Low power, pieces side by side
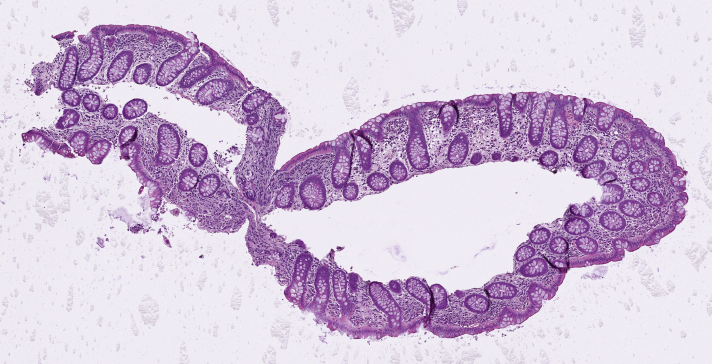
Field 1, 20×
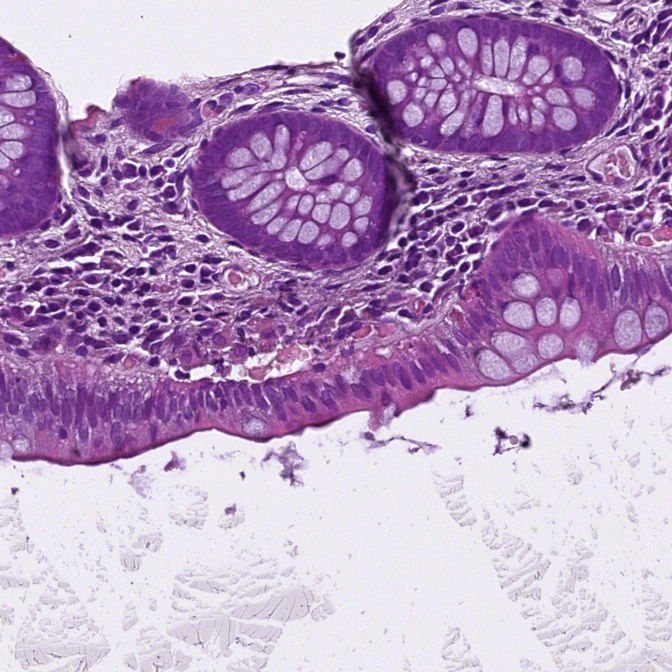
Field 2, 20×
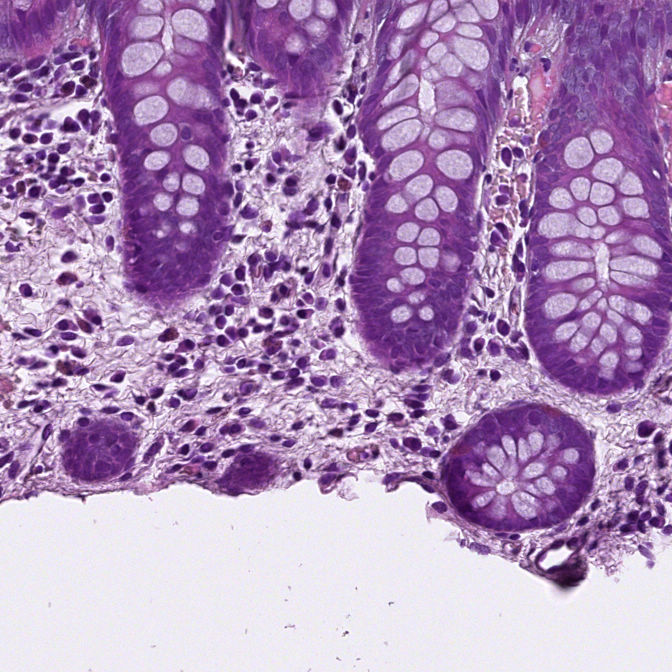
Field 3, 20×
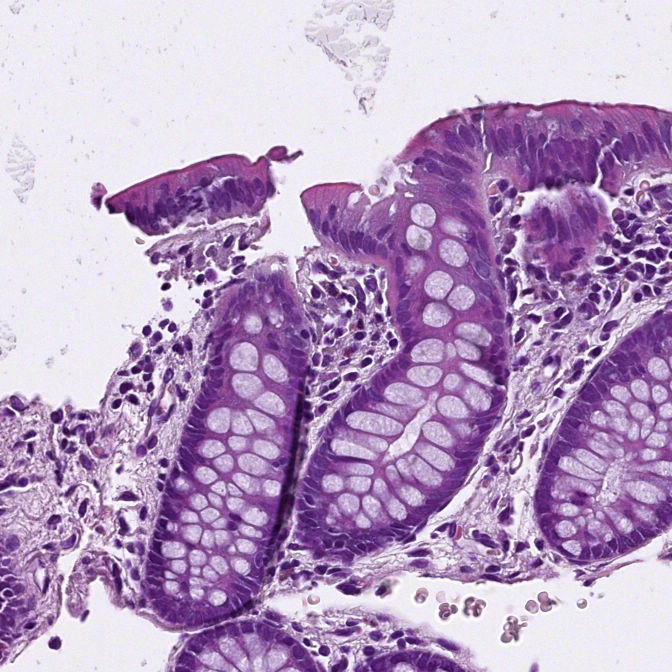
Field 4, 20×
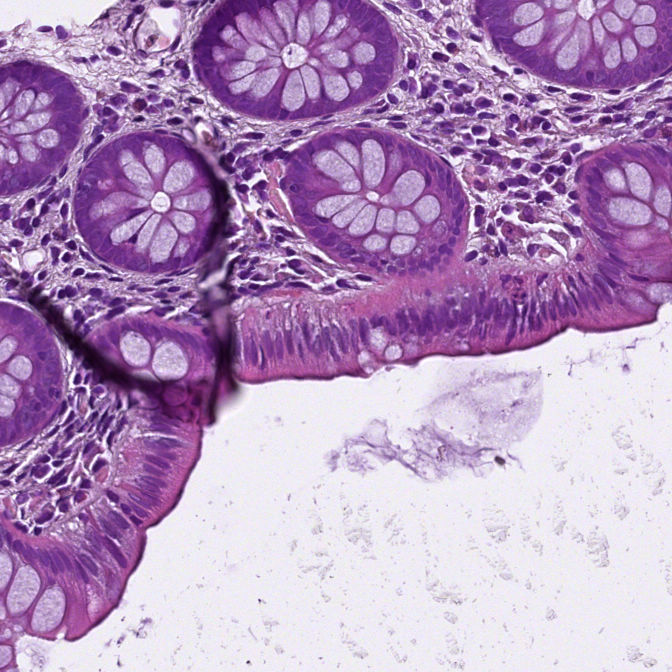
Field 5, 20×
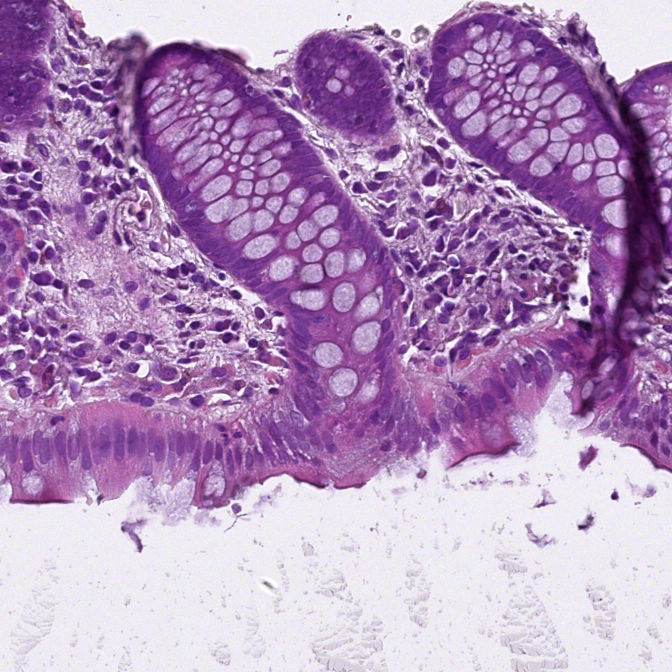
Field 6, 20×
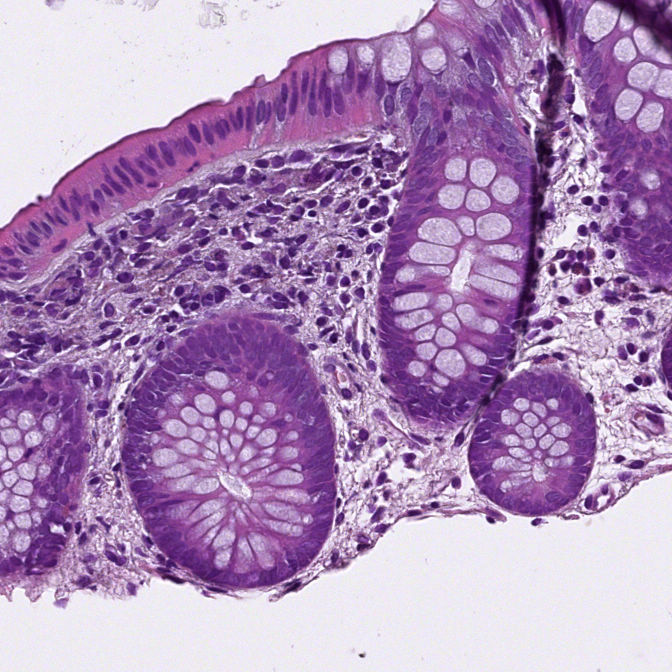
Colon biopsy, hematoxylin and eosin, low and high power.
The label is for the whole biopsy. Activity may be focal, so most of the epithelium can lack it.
Inactive: the epithelium is free of neutrophils.